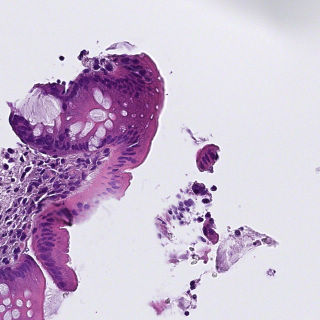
Colonic mucosa, H&E; the field is about 0.3 mm wide.
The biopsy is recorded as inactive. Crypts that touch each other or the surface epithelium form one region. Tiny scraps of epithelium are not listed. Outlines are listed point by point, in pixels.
Epithelium makes up about 50% of the tissue, in 2 regions, 1 cut by the border.
Epithelium:
(148, 55) (110, 54) (107, 59) (115, 66) (112, 72) (86, 70) (68, 84) (59, 80) (35, 84) (33, 90) (59, 102) (59, 111) (50, 123) (43, 119) (31, 122) (16, 110) (11, 112) (9, 121) (16, 135) (44, 153) (65, 157) (106, 146) (113, 152) (84, 190) (53, 203) (36, 219) (31, 245) (34, 256) (23, 253) (15, 265) (0, 267) (0, 319) (46, 319) (42, 268) (61, 291) (77, 288) (77, 275) (69, 265) (66, 227) (87, 219) (102, 201) (124, 195) (133, 178) (131, 171) (147, 157) (158, 129) (165, 88)
(215, 144) (208, 144) (197, 154) (196, 166) (201, 172) (210, 173) (214, 171) (214, 165) (218, 159) (219, 150) (218, 146)